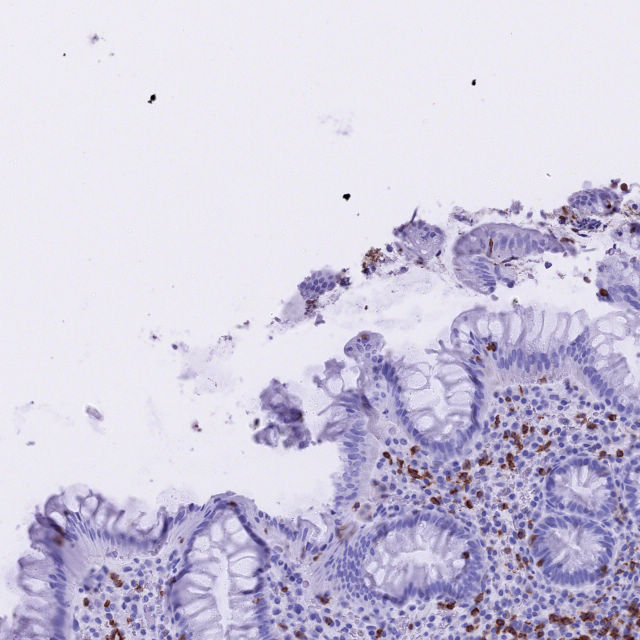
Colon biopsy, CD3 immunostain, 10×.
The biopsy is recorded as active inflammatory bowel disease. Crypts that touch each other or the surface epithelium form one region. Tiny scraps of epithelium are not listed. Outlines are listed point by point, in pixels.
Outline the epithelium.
392,229 394,242 398,248 416,257 433,258 438,256 447,243 446,228 427,222 418,215 417,209 413,211 408,221
452,266 456,277 466,288 489,296 495,302 495,291 504,266 529,256 562,251 566,242 552,232 541,232 511,223 487,223 463,234 455,242
570,197 572,207 591,217 613,215 619,209 621,201 615,187 588,187
619,222 612,232 615,241 639,252 639,221
639,260 600,265 597,299 619,310 593,320 583,309 558,311 544,335 549,314 538,306 525,308 514,299 511,310 490,312 476,304 424,350 436,355 433,365 391,349 382,355 382,335 365,330 344,347 355,365 331,358 323,368 309,368 312,383 330,400 317,414 327,417 316,441 336,443 342,462 332,505 319,516 324,532 307,518 271,516 232,491 202,505 191,500 175,511 162,507 145,528 133,505 89,492 74,498 75,511 65,494 52,496 29,529 31,550 18,562 23,596 9,622 0,616 0,639 69,639 81,572 99,558 152,553 200,513 167,585 179,639 283,639 268,601 268,538 307,568 324,597 381,607 468,602 485,587 487,567 478,539 462,525 419,511 371,527 353,519 377,459 381,423 391,418 418,445 455,457 479,432 493,388 570,375 616,411 639,417 639,381 635,386 626,358 613,348 626,337 639,346; excluding 214,549 219,549 220,552 226,557 228,562 227,570 230,584 227,596 228,606 232,610 231,618 233,622 227,625 225,628 220,624 222,616 219,611 218,600 214,594 214,590 217,586 218,574 213,572 211,570 211,567 213,565 219,564 221,561 219,558 214,556; excluding 431,378 438,380 443,388 442,392 446,404 444,409 447,412 444,418 440,418 436,414 434,404 432,401 415,409 413,409 410,406 410,395 429,389
274,377 258,396 260,409 266,412 268,421 254,435 254,441 272,448 281,445 286,450 305,449 312,444 312,438 299,408 299,397 288,391 287,382
337,272 327,265 317,270 312,269 297,286 293,297 299,301 309,301 330,294 338,283
591,457 573,458 549,472 547,501 564,514 547,517 529,541 542,573 558,585 573,588 604,577 615,556 614,537 598,523 611,516 618,505 615,477
634,458 624,468 623,470 623,484 626,490 626,497 629,502 629,508 639,521 639,456
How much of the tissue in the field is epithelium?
About 50%.